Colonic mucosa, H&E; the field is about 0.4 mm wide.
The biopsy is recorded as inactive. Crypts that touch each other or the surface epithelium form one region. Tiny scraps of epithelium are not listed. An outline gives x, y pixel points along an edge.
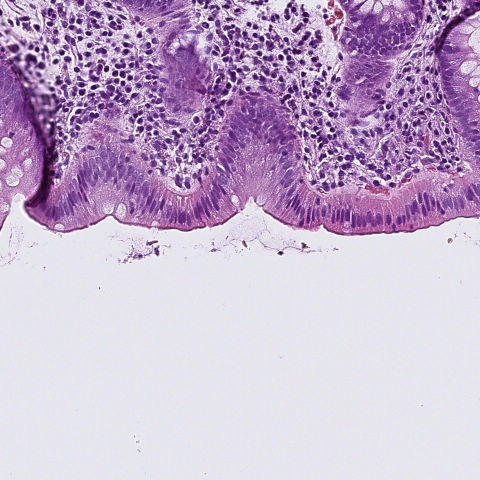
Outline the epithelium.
479,0 461,0 460,12 434,46 469,169 449,181 417,181 390,198 317,194 303,175 301,145 285,111 258,96 245,96 228,115 212,169 189,194 161,181 139,161 129,137 110,125 84,144 57,184 56,148 40,121 36,93 0,44 0,231 17,193 25,197 30,217 62,233 109,216 131,226 189,232 225,223 250,201 289,227 322,227 341,236 411,233 479,218 479,54 469,44 479,27
114,0 133,10 159,9 182,0
192,25 169,35 161,47 167,81 162,100 172,115 180,119 189,116 201,101 207,71 200,55 201,36
424,0 338,0 347,15 341,36 347,56 338,91 342,100 364,113 383,102 394,59 422,26
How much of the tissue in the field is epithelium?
About 45%.